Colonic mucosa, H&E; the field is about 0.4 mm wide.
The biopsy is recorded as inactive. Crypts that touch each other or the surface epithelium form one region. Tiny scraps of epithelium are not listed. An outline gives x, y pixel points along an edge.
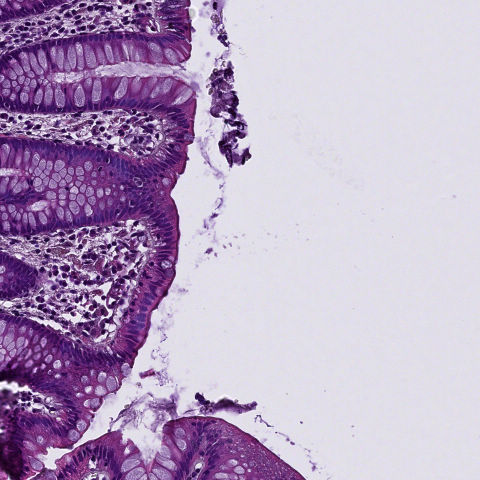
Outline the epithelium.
(190, 0) (156, 0) (155, 32) (49, 39) (0, 59) (0, 110) (40, 116) (146, 112) (162, 134) (142, 157) (93, 144) (0, 135) (0, 235) (28, 238) (135, 221) (142, 224) (146, 248) (137, 287) (108, 341) (83, 344) (0, 311) (0, 382) (28, 386) (53, 401) (47, 412) (11, 417) (0, 434) (0, 479) (185, 479) (199, 458) (204, 467) (198, 479) (306, 479) (257, 439) (214, 417) (168, 422) (150, 460) (117, 431) (79, 444) (131, 374) (153, 313) (174, 282) (181, 230) (172, 192) (195, 137) (198, 97) (192, 85) (172, 74) (120, 75) (114, 67) (184, 63) (193, 46)
(0, 24) (42, 14) (70, 0) (0, 0)
(0, 249) (0, 301) (9, 301) (37, 291) (41, 280) (36, 269)
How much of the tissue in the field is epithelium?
About 60%.